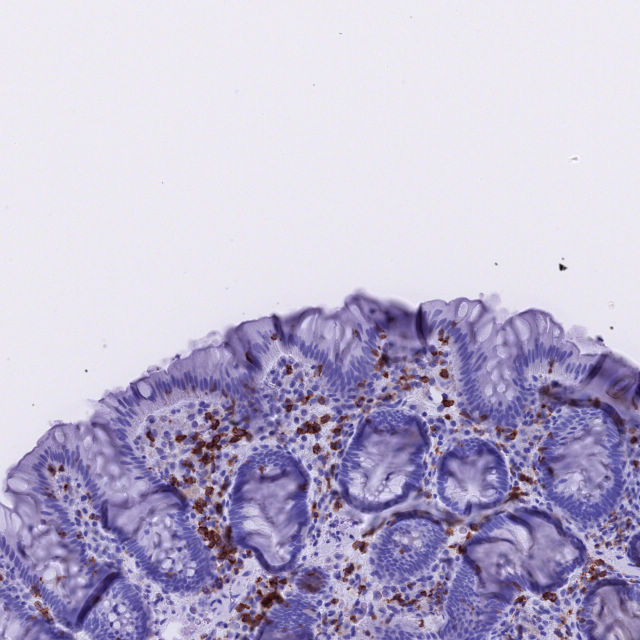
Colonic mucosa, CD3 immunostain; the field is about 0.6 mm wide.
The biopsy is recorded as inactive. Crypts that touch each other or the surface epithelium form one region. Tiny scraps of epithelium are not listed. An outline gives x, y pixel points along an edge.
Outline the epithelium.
(639, 368) (612, 351) (585, 351) (546, 310) (532, 307) (504, 318) (483, 299) (466, 296) (412, 308) (356, 293) (334, 310) (310, 306) (250, 319) (167, 368) (106, 393) (87, 420) (51, 426) (7, 472) (3, 494) (10, 505) (0, 500) (0, 554) (35, 598) (79, 624) (88, 639) (151, 639) (152, 610) (125, 573) (90, 553) (58, 493) (58, 477) (70, 474) (81, 483) (102, 528) (145, 577) (173, 595) (198, 595) (215, 575) (215, 560) (188, 496) (139, 451) (144, 421) (202, 400) (229, 404) (244, 423) (257, 421) (265, 373) (283, 354) (307, 364) (329, 394) (350, 398) (367, 387) (393, 338) (445, 348) (461, 414) (497, 431) (519, 429) (535, 397) (532, 375) (569, 384) (575, 393) (538, 452) (539, 484) (549, 502) (591, 529) (625, 498) (627, 426) (639, 418)
(267, 448) (238, 470) (229, 519) (238, 545) (263, 570) (277, 574) (296, 566) (307, 542) (310, 480) (294, 457)
(418, 417) (382, 411) (359, 426) (338, 468) (344, 501) (365, 513) (377, 513) (418, 490) (429, 446) (427, 428)
(586, 543) (542, 508) (508, 510) (464, 542) (439, 618) (388, 624) (364, 639) (490, 639) (518, 597) (565, 586) (587, 561)
(430, 510) (411, 508) (401, 512) (375, 538) (370, 574) (378, 582) (404, 585) (437, 561) (449, 537) (441, 519)
(474, 437) (460, 440) (440, 457) (436, 469) (439, 500) (447, 509) (464, 518) (503, 506) (511, 485) (510, 471) (502, 452) (488, 441)
(0, 583) (0, 639) (77, 639) (58, 630) (50, 620) (36, 615) (19, 596)
(329, 574) (312, 568) (300, 577) (265, 617) (254, 639) (316, 639) (320, 598) (330, 580)
(585, 592) (578, 613) (579, 627) (587, 639) (639, 639) (639, 585) (631, 585) (622, 577) (604, 577)
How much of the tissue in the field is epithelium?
About 65%.